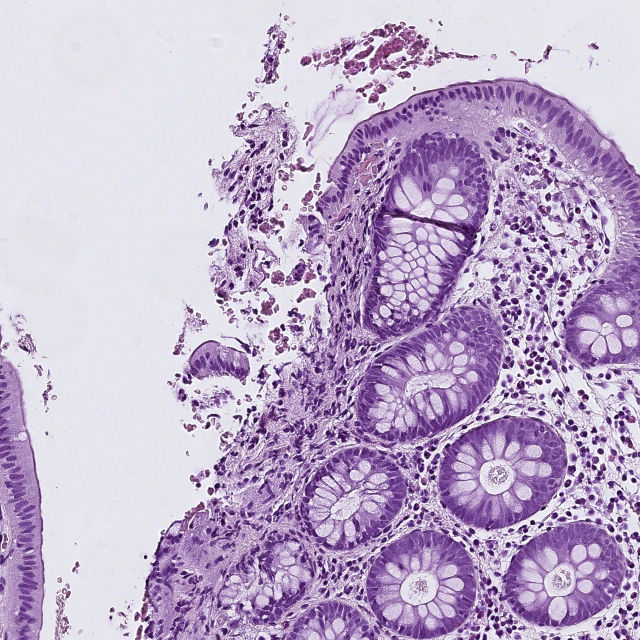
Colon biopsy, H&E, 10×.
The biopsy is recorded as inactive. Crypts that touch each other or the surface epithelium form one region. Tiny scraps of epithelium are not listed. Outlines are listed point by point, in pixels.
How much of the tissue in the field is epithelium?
About 45%.
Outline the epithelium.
354,128 315,206 326,222 351,198 375,150 398,137 406,145 372,223 365,328 384,339 407,334 449,299 489,209 492,173 477,127 496,111 534,124 617,216 605,276 568,316 564,346 587,368 639,363 639,174 586,113 535,83 499,78 414,95
0,325 0,498 12,537 5,639 40,639 45,598 42,492 26,424 23,385 16,368 2,354
185,370 187,375 197,379 223,376 242,379 248,376 251,368 242,350 208,341 191,356
493,314 463,306 380,356 356,400 363,430 406,445 471,415 500,377 505,348
376,450 342,450 305,487 300,515 307,533 322,547 339,553 363,546 400,512 407,494 405,477; excluding 355,491 360,500 357,509 345,519 341,520 333,518 332,507 336,503 341,502 343,499 348,498 349,495
537,418 499,418 463,434 445,450 438,490 455,517 495,531 528,519 552,500 563,479 567,451 561,438; excluding 502,460 512,469 514,473 513,480 506,490 496,494 489,493 480,481 481,468 485,463
292,533 273,532 234,565 218,600 225,624 235,629 267,625 302,600 314,582 316,565
287,631 287,639 378,639 356,608 338,600 325,601 302,615 294,615
418,530 392,542 366,579 367,601 393,632 435,639 452,633 470,615 476,571 463,545 443,533; excluding 405,580 413,573 429,573 436,579 436,593 427,602 419,604 409,603 401,595 401,588
604,530 574,522 524,545 504,576 505,599 513,611 532,624 558,630 608,608 620,592 626,560; excluding 569,566 574,572 574,586 572,590 566,595 550,596 545,587 546,576 560,565